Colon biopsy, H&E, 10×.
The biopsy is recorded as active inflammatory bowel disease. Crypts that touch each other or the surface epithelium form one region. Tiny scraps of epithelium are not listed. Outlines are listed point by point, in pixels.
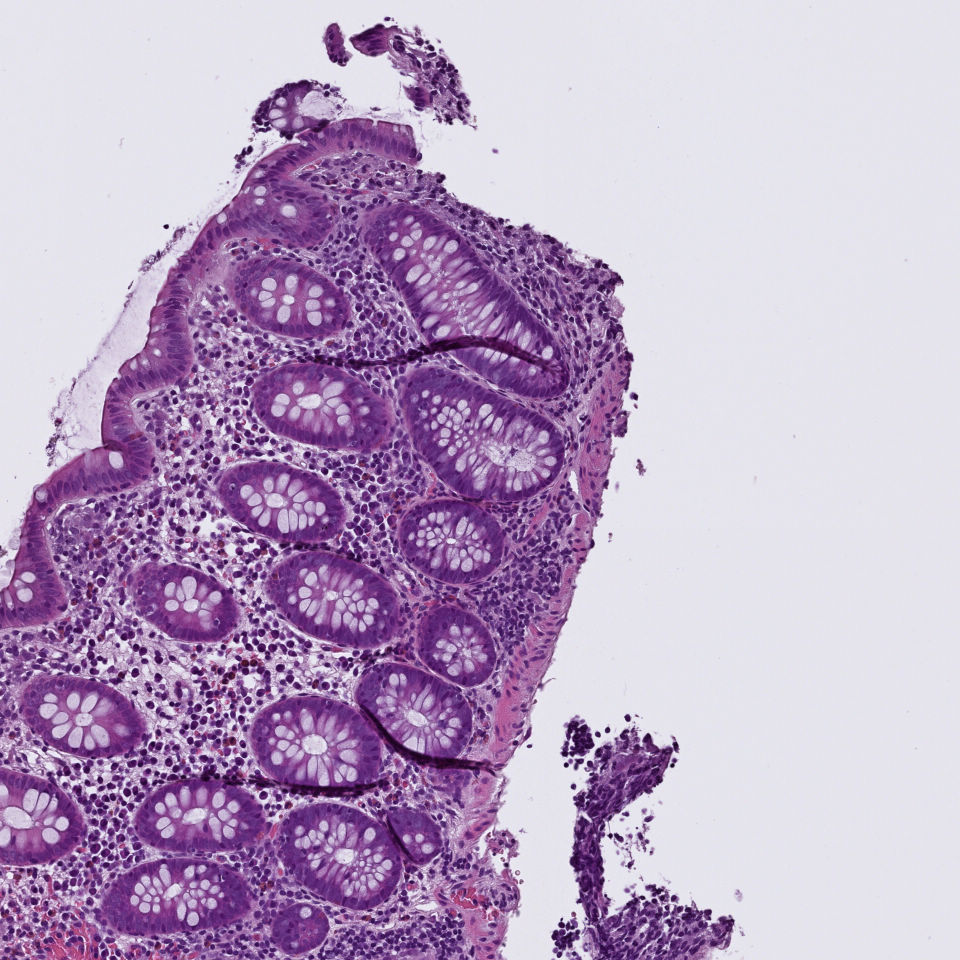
Epithelium:
(410, 126) (306, 114) (302, 106) (315, 91) (306, 80) (279, 88) (260, 104) (256, 130) (276, 131) (283, 144) (251, 169) (239, 193) (206, 223) (170, 269) (151, 311) (143, 349) (122, 365) (107, 389) (100, 445) (34, 490) (20, 528) (10, 581) (0, 590) (0, 631) (43, 624) (62, 610) (65, 596) (48, 547) (49, 521) (59, 508) (74, 500) (133, 488) (149, 477) (155, 454) (136, 423) (133, 400) (174, 384) (188, 373) (193, 359) (188, 306) (203, 285) (220, 275) (224, 245) (235, 238) (298, 248) (322, 241) (334, 226) (337, 212) (293, 172) (320, 157) (349, 150) (417, 164) (423, 154)
(333, 23) (326, 32) (325, 43) (330, 60) (343, 66) (349, 57) (344, 48) (340, 29) (337, 24)
(379, 24) (357, 34) (351, 40) (351, 43) (358, 51) (372, 58) (384, 54) (390, 45) (388, 31)
(406, 86) (404, 89) (407, 96) (414, 104) (414, 108) (417, 111) (423, 111) (431, 106) (429, 93) (423, 84) (414, 83)
(365, 220) (366, 245) (430, 345) (521, 396) (544, 401) (566, 390) (570, 363) (555, 337) (452, 226) (411, 203)
(223, 279) (239, 309) (262, 328) (279, 335) (327, 337) (345, 326) (352, 311) (344, 293) (327, 278) (276, 257) (242, 262) (231, 267)
(256, 385) (255, 410) (278, 435) (324, 448) (368, 452) (389, 434) (392, 415) (388, 404) (338, 369) (286, 364)
(408, 377) (400, 405) (410, 434) (447, 485) (480, 501) (519, 502) (558, 478) (566, 448) (551, 421) (439, 367)
(218, 488) (223, 505) (235, 520) (278, 542) (332, 538) (347, 513) (339, 495) (325, 481) (281, 462) (260, 461) (234, 468)
(405, 516) (401, 549) (411, 564) (435, 580) (469, 585) (502, 563) (504, 533) (493, 517) (467, 502) (425, 501)
(131, 582) (133, 598) (142, 616) (172, 638) (185, 642) (221, 640) (235, 627) (240, 614) (232, 595) (219, 581) (189, 567) (148, 563)
(270, 574) (266, 584) (269, 598) (293, 625) (316, 638) (373, 648) (388, 642) (401, 627) (392, 587) (371, 570) (335, 553) (293, 556)
(434, 608) (418, 630) (418, 651) (422, 659) (454, 683) (466, 687) (483, 683) (492, 674) (496, 663) (496, 647) (489, 631) (463, 609) (455, 606)
(23, 691) (19, 707) (26, 723) (57, 750) (76, 757) (114, 757) (137, 746) (144, 735) (145, 721) (138, 710) (104, 684) (42, 676)
(252, 725) (250, 742) (260, 765) (281, 784) (316, 796) (365, 792) (380, 765) (381, 739) (427, 768) (440, 792) (460, 809) (469, 806) (483, 767) (457, 760) (473, 728) (461, 694) (398, 663) (379, 665) (360, 680) (355, 699) (364, 718) (342, 702) (307, 696) (277, 702)
(0, 768) (0, 864) (38, 865) (71, 852) (86, 831) (76, 805) (44, 779)
(102, 904) (113, 928) (140, 937) (221, 927) (244, 917) (252, 902) (247, 883) (230, 869) (204, 859) (170, 858) (122, 875)
(135, 818) (135, 828) (148, 844) (182, 853) (237, 850) (257, 842) (264, 828) (264, 813) (252, 796) (209, 776) (162, 787)
(278, 829) (277, 846) (295, 879) (355, 911) (381, 905) (396, 889) (404, 861) (426, 865) (443, 845) (439, 826) (412, 809) (378, 822) (357, 809) (318, 803) (293, 811)
(296, 903) (284, 906) (275, 916) (271, 934) (282, 951) (302, 955) (324, 941) (330, 925) (319, 908)
Epithelium makes up about 40% of the tissue, in 20 regions, 2 cut by the border.